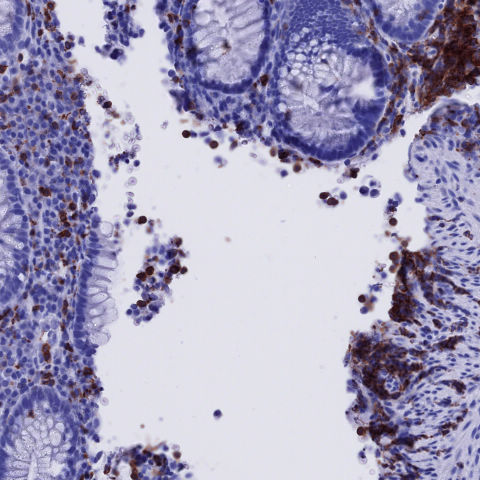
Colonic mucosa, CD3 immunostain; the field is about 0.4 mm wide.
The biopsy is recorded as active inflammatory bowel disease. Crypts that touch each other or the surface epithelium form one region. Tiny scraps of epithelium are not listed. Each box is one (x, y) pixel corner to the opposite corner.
Epithelium makes up about 25% of the tissue, in 7 regions, 6 cut by the border.
Epithelium:
(0, 0) to (25, 56)
(183, 0) to (272, 93)
(270, 0) to (389, 162)
(365, 0) to (440, 42)
(0, 150) to (30, 305)
(72, 214) to (122, 365)
(0, 388) to (80, 479)